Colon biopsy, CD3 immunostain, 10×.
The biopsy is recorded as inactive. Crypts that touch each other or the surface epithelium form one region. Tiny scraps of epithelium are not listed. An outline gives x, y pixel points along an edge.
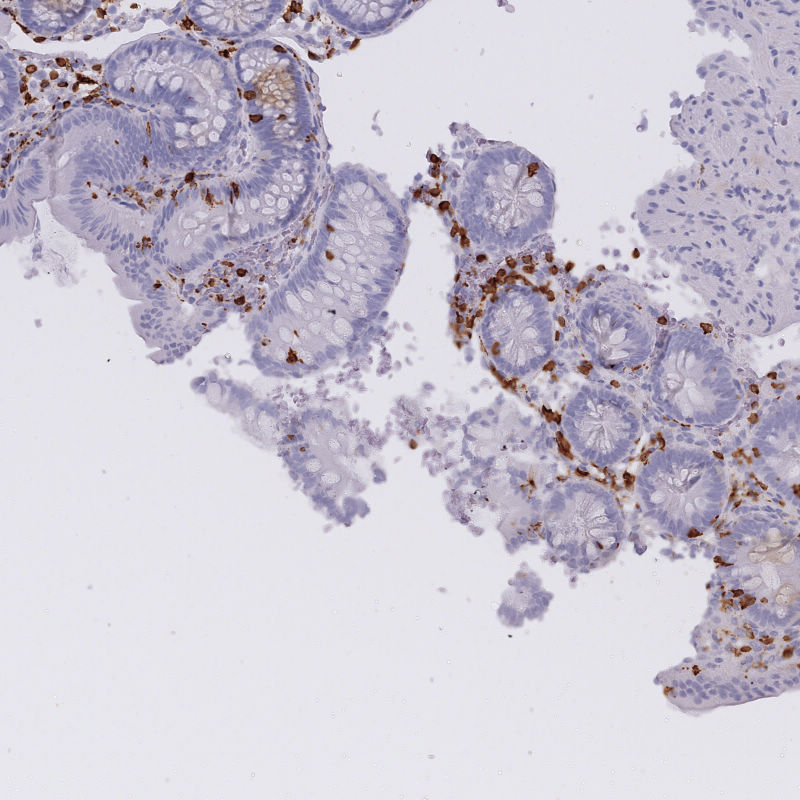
Epithelium makes up about 50% of the tissue, in 16 regions, 7 cut by the border.
Epithelium:
0,50 0,125 15,115 21,103 23,80 15,63
289,0 187,0 197,32 242,43 233,59 180,35 120,46 104,61 103,84 159,112 76,110 0,196 0,248 39,231 45,204 103,255 157,366 183,360 212,330 187,314 176,283 287,229 315,190 321,143 300,60 263,36; excluding 246,112 255,139 256,156 245,173 214,182 194,183 173,194 160,208 143,216 124,212 104,200 105,194 113,194 136,182 182,173 219,156 230,146 238,132 242,113
15,0 21,25 30,34 43,38 69,33 88,17 95,1
318,1 327,16 338,25 360,36 370,37 390,31 404,14 410,0
359,164 333,176 312,252 245,321 250,359 268,379 311,377 354,354 405,272 409,221
517,144 485,150 459,194 457,213 462,227 476,245 493,254 522,249 553,226 558,188 552,170
191,382 193,391 211,406 239,419 244,433 259,443 271,442 290,478 330,519 351,525 371,512 360,495 365,489 344,463 366,459 376,444 357,419 324,406 294,410 215,371
510,277 482,312 480,345 493,373 523,380 540,373 553,359 556,326 540,290
580,311 577,337 592,365 624,375 648,363 651,400 674,421 713,427 738,411 742,399 735,358 698,326 655,335 640,312 641,289 632,282 619,281
621,502 607,488 587,480 569,481 546,500 532,487 519,488 506,501 504,548 513,555 543,543 550,562 572,574 603,569 617,560 630,540
583,385 565,405 563,427 576,454 603,470 620,464 642,435 641,413 625,394 606,386
662,448 636,476 642,516 666,541 695,540 719,522 729,494 727,473 704,448
773,403 756,427 748,465 799,513 799,396
532,572 519,572 511,582 513,592 498,608 498,616 513,626 520,627 526,621 540,619 552,601 552,595
743,515 715,545 716,588 729,609 761,629 796,624 799,532 762,513
799,659 747,669 713,661 679,662 660,671 653,683 678,711 700,716 799,691